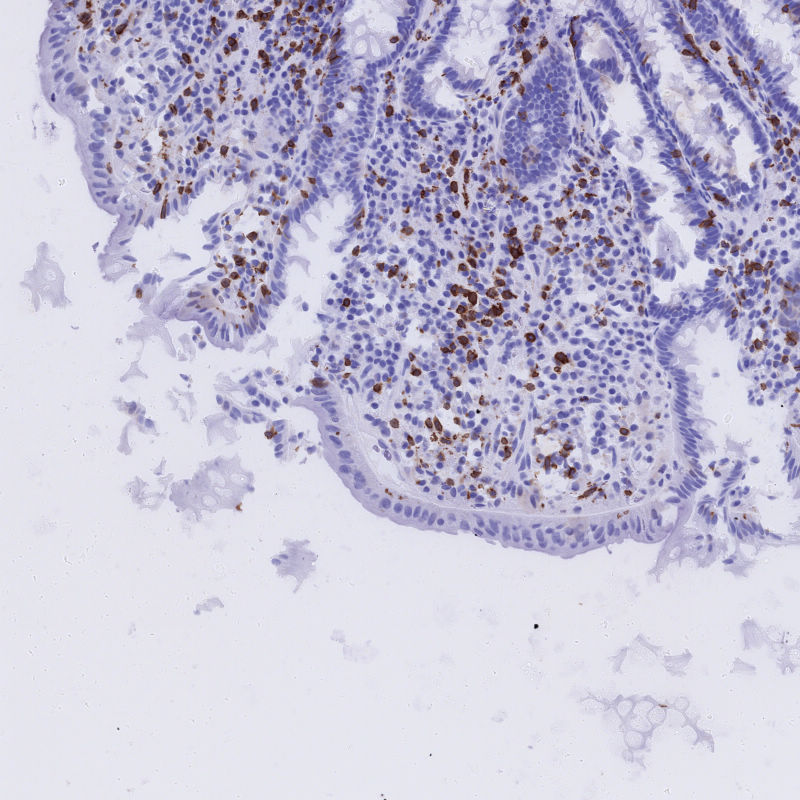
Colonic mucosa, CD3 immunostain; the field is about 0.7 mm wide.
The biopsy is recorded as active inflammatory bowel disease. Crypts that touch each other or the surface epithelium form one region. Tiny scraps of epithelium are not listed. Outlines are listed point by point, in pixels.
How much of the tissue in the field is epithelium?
About 35%.
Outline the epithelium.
46,0 48,9 36,54 39,90 48,106 72,126 73,149 92,202 115,218 115,225 97,257 100,268 135,264 137,259 129,243 139,226 148,231 157,220 180,221 208,183 217,184 227,192 241,181 243,173 237,163 220,161 202,172 192,184 178,188 158,203 130,189 117,176 113,161 112,107 105,103 88,108 90,85 78,63 79,0
427,0 373,0 393,18 393,31 371,28 365,14 348,21 346,14 356,0 337,0 315,127 304,152 305,186 280,218 271,272 245,311 235,314 223,309 203,282 183,288 181,277 158,291 164,278 156,272 148,272 132,290 145,309 151,308 165,323 193,322 195,335 213,347 242,352 251,339 267,330 287,299 288,269 293,264 309,269 307,258 291,253 298,248 293,231 300,228 314,241 317,234 307,217 320,221 321,205 334,208 338,196 350,209 337,228 340,236 328,247 335,255 348,250 362,230 367,211 363,178 377,118 379,77 409,47
522,0 471,3 466,19 461,4 468,0 449,0 437,34 403,81 404,104 421,119 456,121 460,111 439,103 437,92 445,85 456,93 474,95 487,87 513,38; excluding 499,33 501,37 485,64 479,63 476,66 467,67 456,58 453,52 456,49 458,39 470,35 474,30 481,36 486,31 491,34
588,0 593,8 569,24 572,51 558,44 548,48 508,103 497,163 500,173 522,189 560,174 573,141 577,75 594,110 599,141 630,162 624,172 643,233 648,237 657,232 651,273 672,282 677,268 687,267 690,255 675,231 651,211 650,205 668,187 634,165 647,151 645,141 656,144 653,158 665,168 664,175 675,179 673,209 695,232 694,255 701,261 719,244 722,232 693,177 713,195 736,203 760,193 771,154 758,117 699,43 717,44 722,25 770,101 799,130 799,104 790,91 796,81 794,65 782,59 779,44 768,38 760,42 750,33 743,9 749,0 741,0 740,6 730,0 683,0 694,36 671,0; excluding 742,127 755,147 754,152 757,155 757,158 749,165 748,170 753,184 751,186 743,181 738,174 737,157 733,147 733,141 740,135; excluding 628,83 634,89 634,95 644,116 640,121 640,129 631,134 624,142 621,142 622,133 616,129 616,123 612,119 607,118 609,104 614,103 615,100 612,94 613,89; excluding 659,26 663,28 663,33 669,36 669,43 679,55 679,59 686,72 694,77 693,81 695,83 689,84 685,82 682,73 669,73 666,77 666,91 663,94 661,93 662,90 660,88 662,71 657,60 657,54 661,50 661,47 655,39 650,38 651,34 658,32
761,0 767,8 763,15 773,24 786,23 791,29 790,36 795,42 792,52 799,59 799,0
217,214 212,215 201,227 207,238 203,248 210,253 217,250 222,243 222,228 220,217
256,369 240,379 240,384 248,397 244,406 226,396 218,396 215,403 221,413 234,423 246,425 262,423 265,426 264,435 273,449 275,458 280,463 290,461 297,455 299,446 307,440 307,434 302,430 294,429 286,419 271,419 263,413 262,406 271,413 276,413 282,402 265,391 269,383 264,372
799,546 799,518 787,534 764,527 760,520 756,495 773,501 783,494 766,494 742,484 748,466 760,462 757,455 749,457 745,450 750,439 737,442 727,435 725,454 705,465 702,463 705,456 715,453 716,445 708,432 714,422 704,416 700,404 704,388 697,374 688,367 699,363 695,336 700,327 715,333 721,326 731,342 743,341 742,312 724,288 724,273 719,267 708,271 703,287 681,285 672,290 667,301 654,293 649,300 650,316 664,323 654,340 656,361 672,384 670,414 675,459 673,475 663,495 634,508 563,519 440,506 400,493 379,479 361,446 341,392 320,370 314,372 295,403 316,418 323,458 350,495 377,518 385,518 398,526 453,536 471,534 491,545 499,543 505,549 573,559 601,548 608,550 611,545 627,540 657,544 659,550 652,569 656,576 672,564 692,560 698,568 708,568 719,559 726,572 746,577 751,560 755,559 744,554 741,544 752,546 753,555 769,546
799,262 789,269 781,279 781,298 778,303 777,324 781,332 788,340 798,345
787,437 779,448 782,455 780,471 785,475 787,484 792,487 794,498 799,500 799,446 792,438